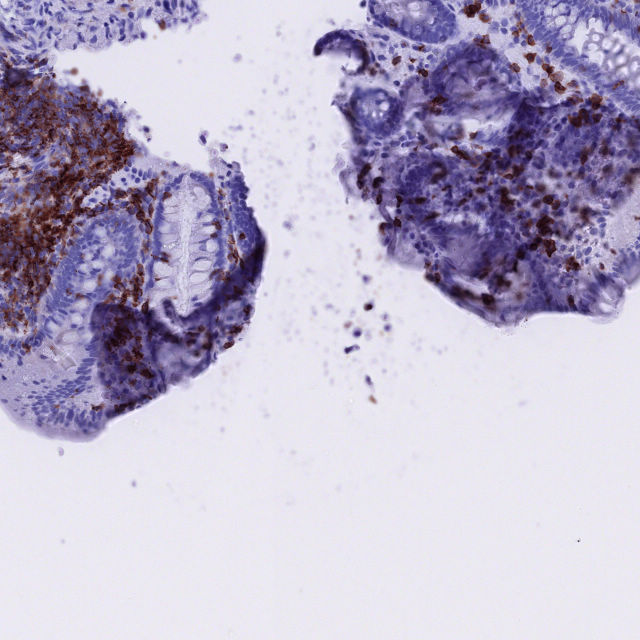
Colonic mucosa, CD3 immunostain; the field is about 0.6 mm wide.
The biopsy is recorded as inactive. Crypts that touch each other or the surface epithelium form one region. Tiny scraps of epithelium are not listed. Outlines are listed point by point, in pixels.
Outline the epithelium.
316,41 313,51 317,56 337,56 353,60 357,64 350,72 353,76 361,74 370,65 370,58 363,44 343,30 330,32
529,108 505,57 469,42 447,47 425,77 410,79 396,95 383,87 357,87 345,113 354,127 387,137 406,110 417,106 423,129 434,139 506,146 522,133
367,0 376,22 411,40 442,43 459,32 456,16 440,0
517,0 542,48 619,103 639,126 639,21 594,0
123,217 95,221 70,245 48,284 38,330 22,339 0,335 0,407 26,428 84,440 115,415 114,405 96,398 96,355 105,312 139,265 136,230
188,170 173,175 158,196 148,268 148,343 165,390 181,387 210,363 221,298 219,199 206,175
394,165 408,215 441,251 441,289 490,325 515,329 546,312 610,319 639,282 639,185 615,219 602,261 572,280 544,269 451,156 417,151
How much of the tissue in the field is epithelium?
About 40%.